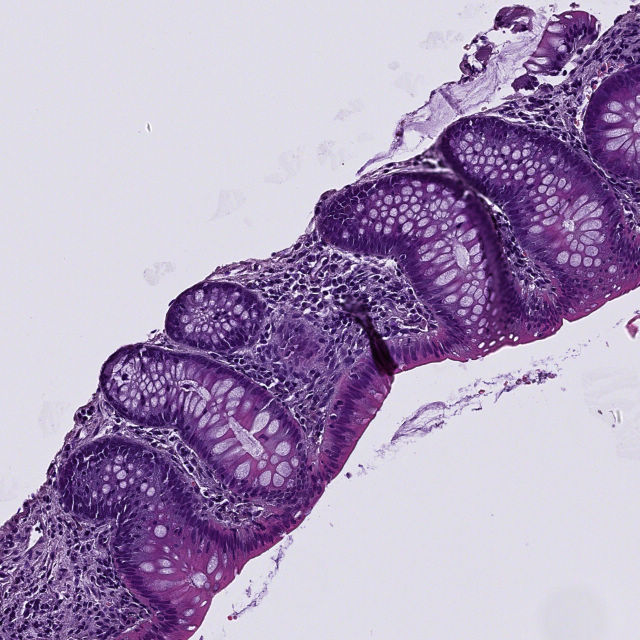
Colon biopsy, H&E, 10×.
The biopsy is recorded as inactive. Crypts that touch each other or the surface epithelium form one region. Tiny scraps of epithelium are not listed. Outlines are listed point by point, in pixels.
Epithelium:
(583, 156) (545, 133) (486, 115) (456, 121) (438, 141) (449, 167) (509, 217) (523, 249) (549, 274) (546, 291) (517, 281) (482, 204) (441, 173) (396, 172) (321, 204) (316, 226) (323, 239) (394, 260) (436, 325) (372, 342) (338, 390) (317, 454) (265, 389) (223, 363) (143, 344) (108, 359) (100, 388) (120, 416) (175, 430) (225, 485) (261, 507) (248, 524) (224, 526) (201, 511) (193, 483) (157, 451) (119, 436) (81, 447) (54, 483) (59, 500) (83, 520) (117, 523) (117, 571) (149, 609) (146, 620) (115, 639) (192, 637) (213, 598) (305, 520) (397, 374) (543, 340) (639, 287) (639, 232)
(494, 19) (494, 25) (499, 29) (525, 32) (533, 26) (537, 17) (534, 11) (527, 6) (513, 5) (502, 9)
(596, 18) (584, 11) (567, 11) (549, 21) (523, 64) (523, 74) (511, 83) (512, 88) (533, 89) (540, 78) (560, 70) (575, 51) (592, 44) (601, 30)
(639, 66) (605, 81) (584, 119) (586, 142) (599, 164) (609, 173) (638, 182)
(167, 313) (165, 329) (172, 340) (220, 353) (253, 345) (267, 318) (265, 303) (254, 293) (221, 281) (203, 281) (187, 289)
(294, 316) (286, 320) (277, 329) (279, 341) (287, 347) (288, 363) (295, 367) (306, 366) (317, 355) (321, 347) (321, 339) (306, 323)
Epithelium makes up about 60% of the tissue, in 6 regions, 2 cut by the border.